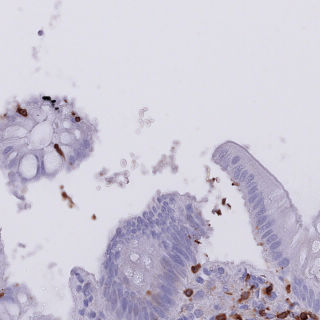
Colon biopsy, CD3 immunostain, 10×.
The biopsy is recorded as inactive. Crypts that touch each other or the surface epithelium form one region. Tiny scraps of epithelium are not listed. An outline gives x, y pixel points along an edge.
Epithelium:
91,122 58,97 32,96 0,115 1,169 13,185 75,170 94,151
195,195 160,192 142,212 118,222 98,278 109,319 173,316 213,231
224,141 211,160 241,196 265,261 294,299 319,317 319,207 306,224 283,183 244,145
0,289 0,319 60,319 53,314 38,312 38,300 25,284 13,282
Epithelium makes up about 65% of the tissue, in 4 regions, 4 cut by the border.